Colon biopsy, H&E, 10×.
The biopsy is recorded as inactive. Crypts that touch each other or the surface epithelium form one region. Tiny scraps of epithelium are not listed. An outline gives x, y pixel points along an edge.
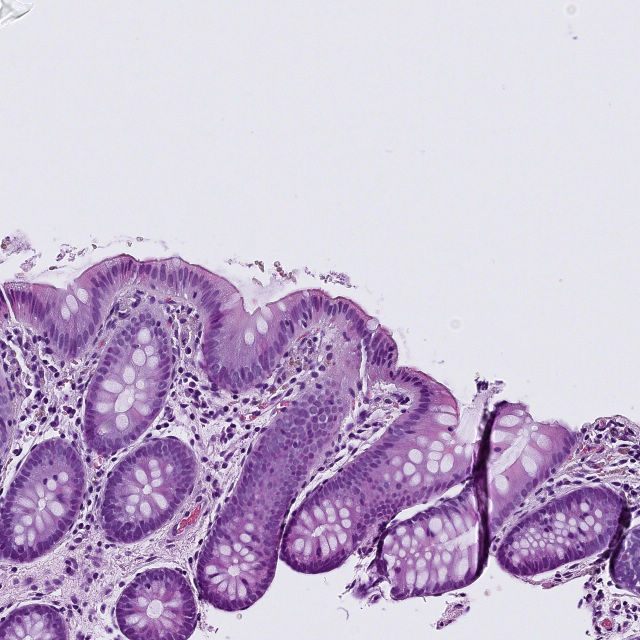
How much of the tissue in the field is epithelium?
About 60%.
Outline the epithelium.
(0, 285) (0, 328) (21, 321) (67, 361) (86, 351) (124, 288) (186, 299) (204, 319) (205, 375) (233, 394) (267, 380) (304, 333) (332, 336) (329, 368) (263, 430) (199, 555) (200, 592) (226, 612) (262, 598) (279, 560) (310, 575) (339, 568) (376, 524) (373, 566) (395, 599) (465, 588) (482, 574) (494, 535) (582, 438) (505, 399) (480, 438) (464, 441) (450, 390) (399, 365) (387, 328) (321, 289) (249, 311) (231, 282) (198, 264) (131, 255) (98, 262) (65, 288); excluding (525, 438) (527, 440) (527, 442) (522, 451) (517, 455) (515, 460) (503, 471) (493, 478) (491, 478) (490, 477) (490, 468) (494, 465) (504, 452) (512, 446) (514, 441) (519, 437); excluding (404, 390) (407, 393) (408, 406) (365, 451) (317, 487) (290, 514) (292, 502) (363, 390) (379, 383)
(0, 366) (0, 457) (11, 438) (9, 425) (15, 407)
(151, 308) (130, 316) (119, 328) (93, 375) (85, 400) (84, 438) (100, 456) (115, 454) (138, 439) (165, 404) (175, 360) (168, 322)
(60, 439) (34, 449) (9, 485) (0, 507) (2, 559) (27, 564) (43, 557) (77, 519) (87, 477) (76, 451)
(186, 444) (174, 438) (159, 439) (130, 453) (114, 468) (100, 511) (108, 538) (128, 545) (139, 542) (175, 516) (198, 475) (197, 460)
(627, 502) (605, 487) (582, 487) (561, 496) (507, 533) (498, 548) (498, 563) (511, 575) (531, 577) (591, 557) (624, 533) (631, 520)
(0, 624) (0, 639) (69, 639) (63, 618) (45, 604) (25, 605)
(139, 574) (117, 601) (115, 616) (120, 630) (129, 639) (188, 639) (196, 626) (198, 608) (187, 579) (168, 568)
(639, 525) (632, 531) (628, 546) (619, 547) (613, 552) (609, 566) (610, 576) (615, 584) (638, 596)